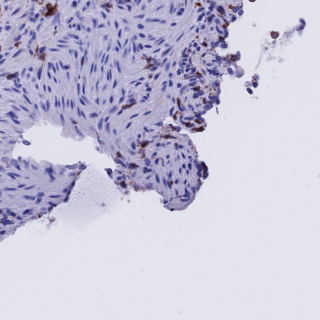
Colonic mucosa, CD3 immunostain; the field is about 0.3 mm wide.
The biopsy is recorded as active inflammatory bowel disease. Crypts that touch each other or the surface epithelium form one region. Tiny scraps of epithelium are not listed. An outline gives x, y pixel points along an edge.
There is no epithelium in this field.